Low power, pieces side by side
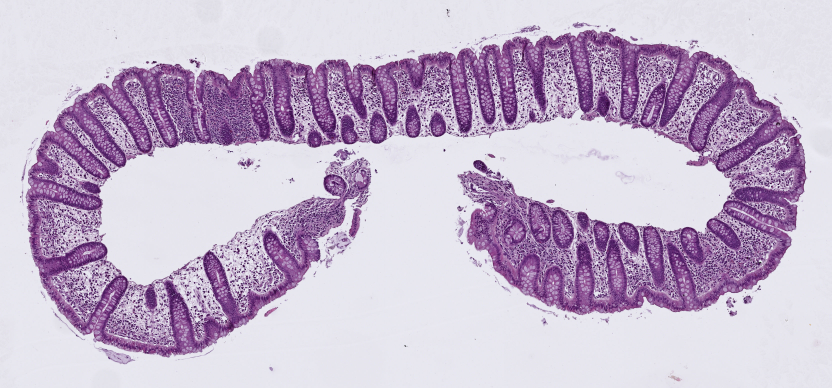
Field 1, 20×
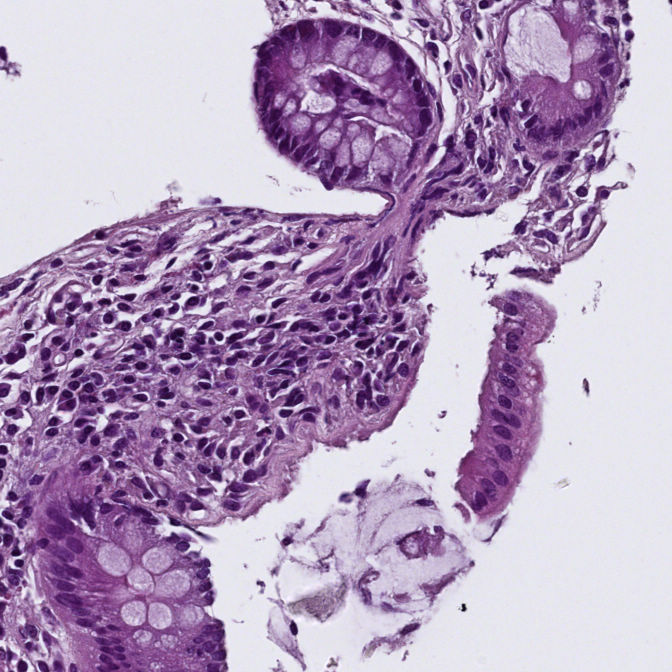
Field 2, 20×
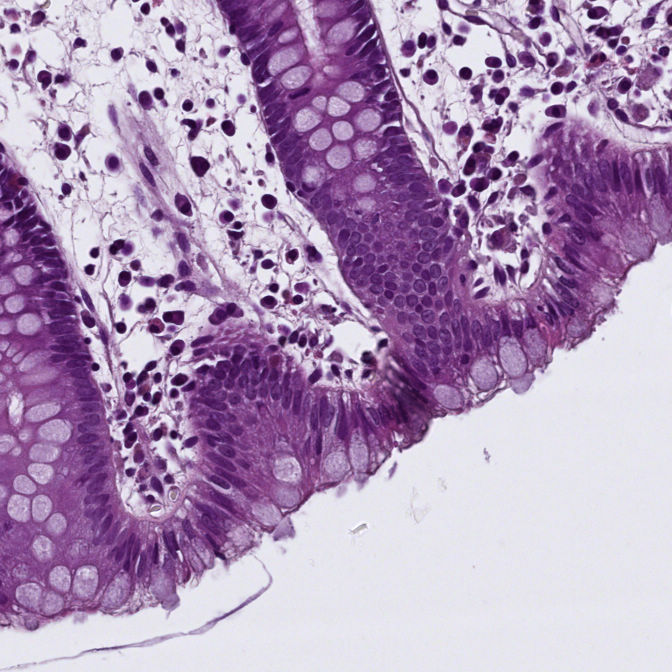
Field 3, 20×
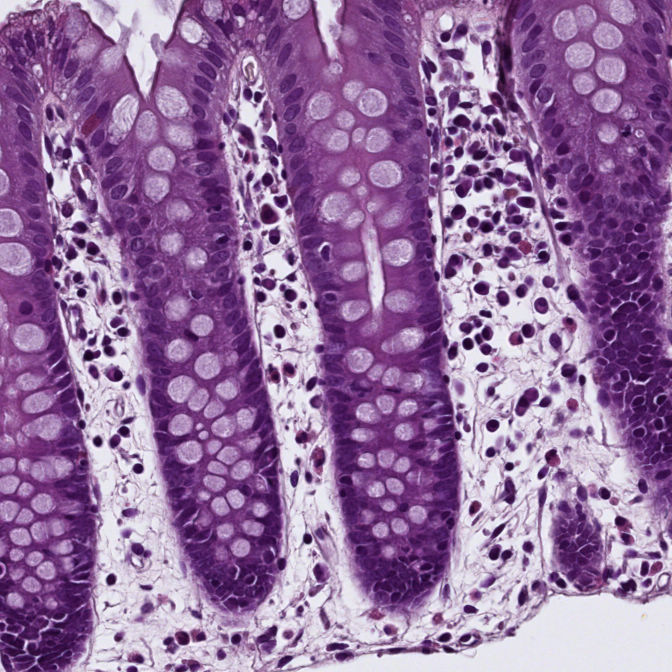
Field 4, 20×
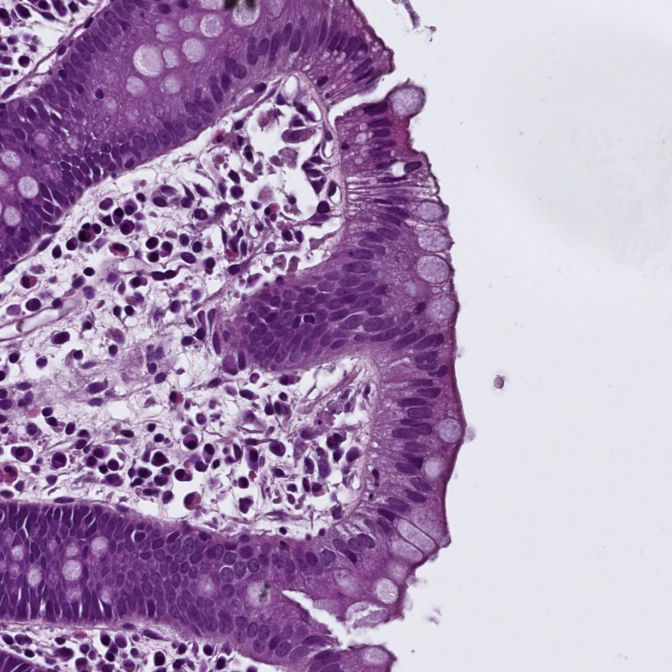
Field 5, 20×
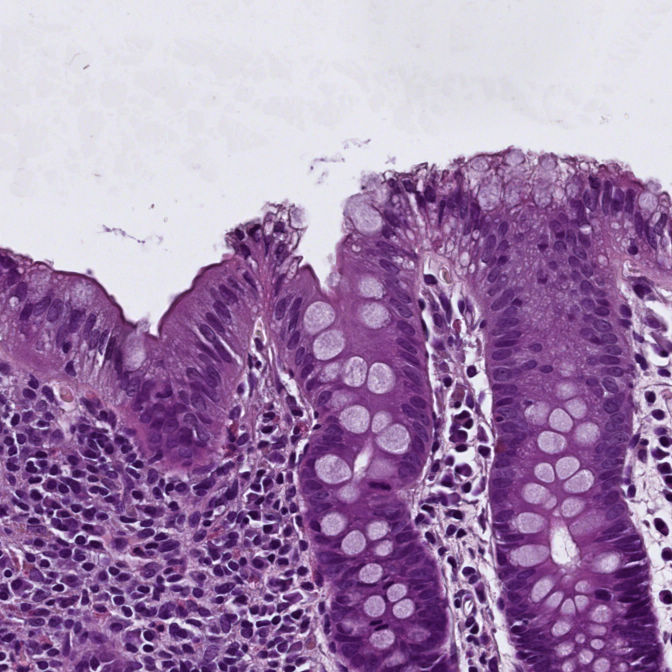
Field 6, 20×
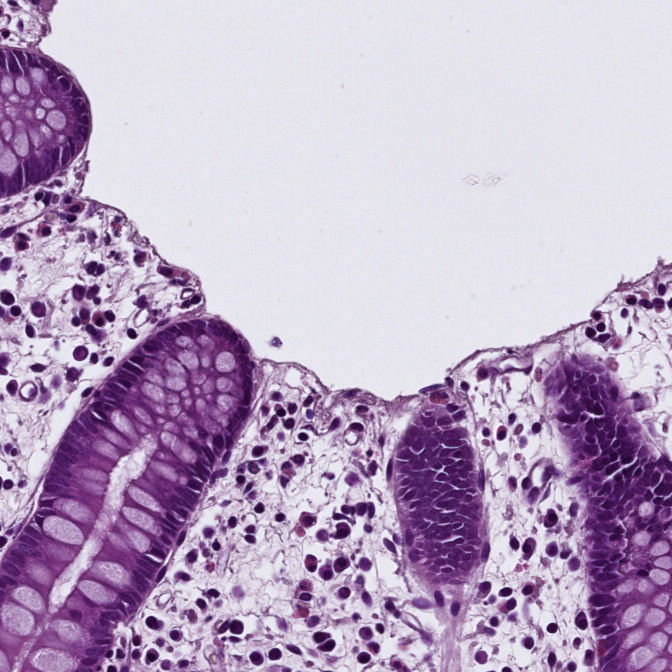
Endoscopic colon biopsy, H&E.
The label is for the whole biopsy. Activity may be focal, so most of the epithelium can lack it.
No active colitis: no neutrophils within the epithelium.